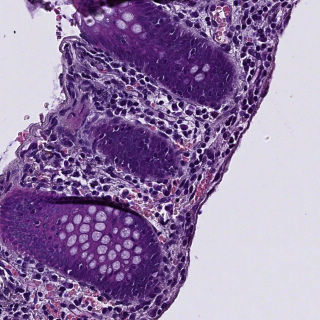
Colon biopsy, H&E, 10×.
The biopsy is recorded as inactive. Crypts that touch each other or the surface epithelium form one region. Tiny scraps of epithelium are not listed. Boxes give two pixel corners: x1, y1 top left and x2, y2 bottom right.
Epithelium makes up about 40% of the tissue, in 3 regions, 2 cut by the border.
Epithelium:
x1=71 y1=0 x2=238 y2=107
x1=92 y1=119 x2=180 y2=180
x1=0 y1=189 x2=163 y2=303